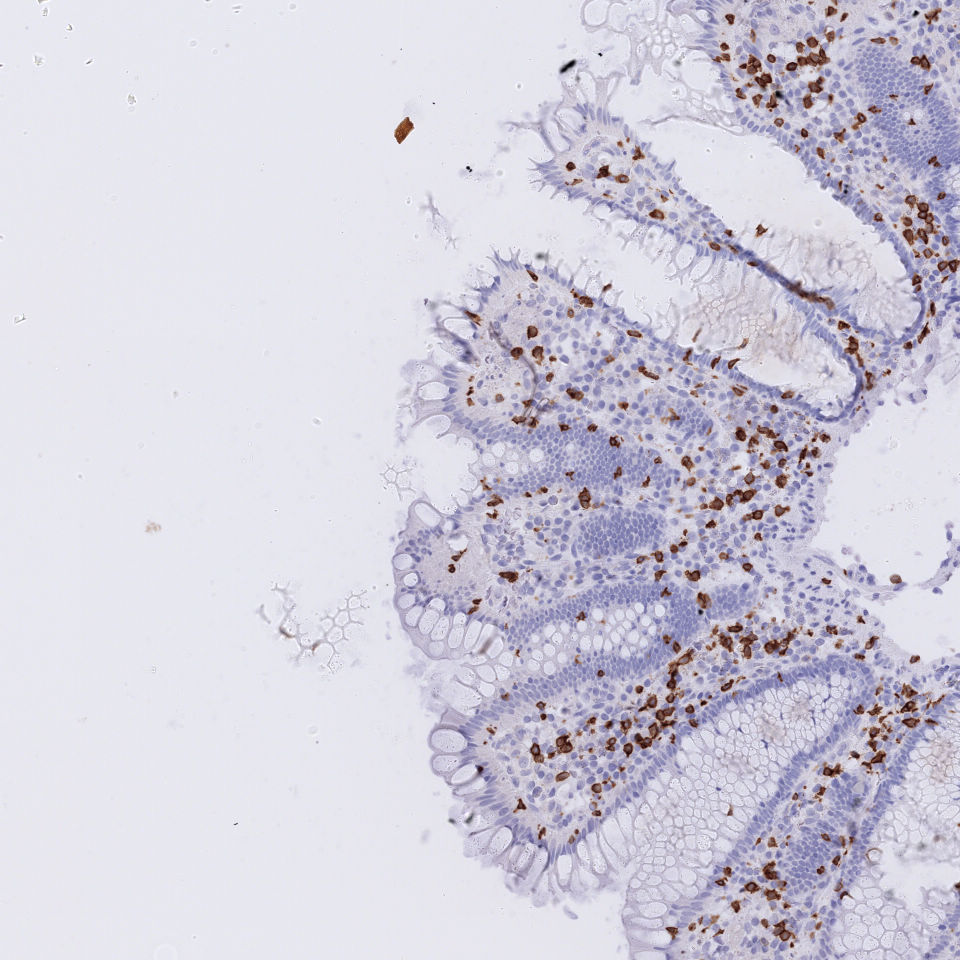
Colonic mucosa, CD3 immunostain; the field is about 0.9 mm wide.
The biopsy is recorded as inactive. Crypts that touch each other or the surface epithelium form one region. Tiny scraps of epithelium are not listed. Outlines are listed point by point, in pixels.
Epithelium:
753,0 666,1 661,22 656,16 645,22 648,34 630,35 625,66 593,76 594,102 580,83 589,61 573,59 560,68 560,100 541,103 535,121 526,112 525,121 508,123 536,132 552,154 532,160 540,177 530,182 540,191 551,186 553,199 562,193 586,201 583,214 607,232 611,222 596,208 634,222 631,233 616,236 625,246 637,242 653,263 667,243 652,257 648,230 669,235 665,270 672,263 676,272 668,279 682,283 710,259 691,280 697,300 682,308 669,301 675,324 657,310 656,326 646,312 646,323 630,319 617,304 621,291 604,284 600,271 589,270 583,288 575,285 586,258 575,271 564,265 567,278 559,273 563,260 553,266 548,250 533,255 544,263 535,268 519,261 519,249 510,248 509,259 494,249 488,259 497,273 476,268 475,284 465,284 476,295 426,304 432,333 454,359 440,365 431,351 401,369 414,384 405,390 412,425 426,420 440,437 468,440 476,453 467,469 473,487 460,489 466,502 454,496 449,513 426,495 415,499 390,561 402,630 469,690 467,705 447,704 429,732 429,767 462,803 464,855 499,867 535,905 615,893 625,877 620,923 628,959 690,959 690,929 806,772 874,705 878,676 862,656 833,652 728,692 689,715 581,826 553,834 507,785 491,738 592,686 660,671 705,632 754,611 759,591 747,581 707,589 655,577 498,613 475,523 483,512 555,490 664,493 679,487 682,474 660,451 590,419 516,423 480,409 469,390 479,362 473,345 509,287 523,279 548,283 669,357 836,425 853,415 866,380 823,319 884,349 919,334 928,298 911,251 880,207 792,132 745,107 726,37; excluding 854,384 846,391 843,391 837,395 833,401 830,399 821,399 817,396 819,391 823,388 821,385 808,384 805,388 803,388 802,386 793,387 789,383 785,385 768,384 742,372 739,367 746,363 750,363 752,367 755,367 762,364 762,361 766,356 776,358 781,364 785,364 796,370 801,370 807,376 810,373 820,377 824,374 825,379 830,381 836,378 838,371 833,365 831,367 827,363 828,358 821,352 821,349 825,347 829,350 831,356 837,363 848,369 847,374 849,377 854,379; excluding 573,153 593,133 604,132 618,139 618,147 614,154 620,157 627,150 630,150 634,161 637,163 637,168 643,171 650,181 663,184 669,192 700,214 717,233 720,241 703,240 687,233 677,225 670,225 662,219 645,213 643,210 644,206 650,199 648,195 651,187 649,183 642,184 636,179 631,179 624,182 624,187 621,190 613,187 603,191 596,189 588,183 599,178 596,173 575,174 576,164 572,160; excluding 693,50 703,52 706,55 705,57 694,58 695,61 709,62 711,65 710,70 715,70 718,73 718,77 714,80 717,85 712,86 709,94 705,94 702,90 690,88 682,78 679,70 682,65 682,59; excluding 621,79 628,75 630,83 638,85 645,64 650,64 660,76 663,60 672,57 678,49 676,40 683,38 685,42 680,46 686,50 672,61 677,75 664,70 672,79 670,83 685,86 686,97 678,99 683,105 663,105 660,111 665,116 655,120 647,117 638,124 653,129 669,119 686,119 737,136 756,134 774,139 773,146 802,163 807,178 818,182 822,190 830,189 835,201 848,207 863,225 872,226 870,231 878,235 879,244 892,245 905,273 889,285 877,276 871,255 864,248 857,249 855,240 842,243 822,235 794,234 787,240 784,228 770,233 768,227 757,227 756,240 760,243 768,239 764,257 753,248 744,247 709,205 681,186 682,178 674,170 676,160 662,162 651,152 651,142 641,141 622,116 609,111 608,104
859,41 853,70 870,123 884,141 890,164 920,185 959,257 959,113 928,67 899,40 877,36
668,521 657,510 620,507 594,513 572,530 570,546 575,554 594,561 652,551 668,535
647,391 645,397 650,412 661,424 702,447 713,448 717,445 719,429 702,404 688,397 663,392 657,387
959,681 907,730 874,793 864,774 844,771 788,843 775,878 789,898 820,893 840,872 811,959 943,959 959,933 959,880 923,888 915,912 880,885 879,846 901,844 903,864 959,867
Epithelium makes up about 55% of the tissue, in 5 regions, 3 cut by the border.